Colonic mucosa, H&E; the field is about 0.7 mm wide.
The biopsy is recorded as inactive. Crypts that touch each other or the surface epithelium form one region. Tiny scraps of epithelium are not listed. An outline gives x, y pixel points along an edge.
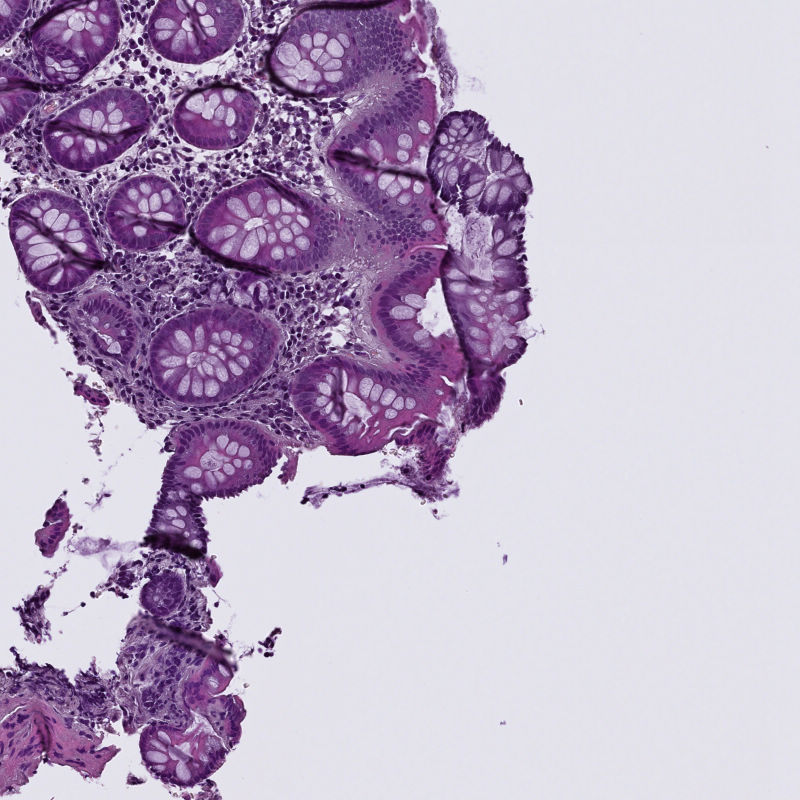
Epithelium makes up about 55% of the tissue, in 16 regions, 5 cut by the border.
Epithelium:
(0, 60) (1, 137) (13, 130) (34, 106) (39, 92) (36, 85) (23, 72)
(31, 0) (0, 0) (0, 46) (16, 35) (27, 17)
(115, 0) (59, 0) (32, 25) (34, 55) (49, 82) (64, 86) (79, 81) (111, 53) (122, 25)
(145, 99) (126, 88) (96, 93) (47, 125) (45, 145) (56, 162) (78, 172) (110, 163) (149, 130)
(146, 31) (154, 49) (167, 59) (200, 65) (234, 45) (245, 14) (238, 0) (160, 0)
(229, 80) (190, 90) (174, 111) (174, 125) (191, 145) (219, 151) (238, 146) (249, 136) (257, 113) (257, 99) (252, 92)
(307, 0) (271, 40) (264, 69) (302, 100) (375, 89) (326, 152) (328, 173) (356, 208) (256, 178) (204, 210) (198, 245) (226, 267) (265, 276) (339, 262) (375, 271) (369, 313) (394, 361) (323, 358) (300, 372) (292, 397) (332, 454) (369, 454) (393, 440) (417, 452) (435, 483) (460, 438) (496, 412) (504, 371) (527, 348) (522, 208) (533, 183) (482, 115) (439, 117) (423, 60) (430, 30) (410, 0); excluding (438, 282) (442, 288) (453, 332) (434, 335) (424, 327) (421, 313) (426, 306) (428, 292); excluding (451, 208) (457, 208) (464, 216) (476, 213) (490, 221) (490, 232) (484, 237) (487, 244) (486, 254) (481, 257) (477, 254) (471, 256) (458, 254) (447, 244) (450, 227) (448, 211)
(40, 190) (12, 207) (10, 239) (28, 281) (45, 293) (61, 294) (84, 285) (101, 268) (103, 256) (80, 203) (60, 192)
(153, 174) (121, 185) (107, 208) (107, 223) (115, 241) (137, 252) (157, 249) (180, 235) (185, 226) (181, 196) (169, 181)
(74, 382) (75, 394) (82, 395) (84, 399) (87, 399) (91, 403) (98, 404) (103, 407) (109, 404) (110, 402) (109, 399) (105, 394) (96, 391) (93, 388) (90, 388) (81, 382) (76, 381)
(82, 298) (74, 317) (93, 349) (108, 360) (126, 364) (138, 342) (139, 325) (134, 315) (106, 292) (94, 292)
(275, 323) (234, 305) (182, 315) (166, 324) (150, 347) (152, 378) (184, 404) (227, 400) (270, 365) (281, 336)
(60, 498) (47, 511) (43, 526) (35, 533) (35, 543) (40, 552) (47, 557) (54, 554) (70, 525) (69, 509)
(248, 421) (205, 419) (175, 432) (175, 450) (163, 473) (145, 541) (140, 544) (196, 560) (213, 586) (221, 573) (213, 556) (206, 556) (209, 534) (202, 503) (230, 498) (262, 483) (283, 455) (288, 459) (278, 476) (282, 482) (292, 479) (298, 456) (291, 449) (301, 445) (277, 439)
(169, 570) (153, 574) (140, 593) (142, 606) (158, 618) (175, 611) (182, 603) (185, 594) (183, 580)
(226, 651) (213, 654) (183, 684) (182, 714) (172, 722) (155, 723) (140, 737) (144, 764) (167, 785) (185, 789) (199, 784) (223, 765) (240, 740) (246, 711) (226, 692) (238, 667)